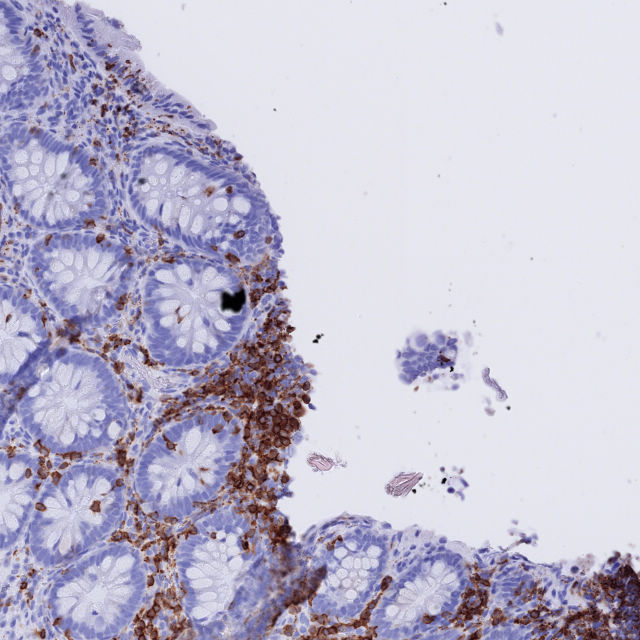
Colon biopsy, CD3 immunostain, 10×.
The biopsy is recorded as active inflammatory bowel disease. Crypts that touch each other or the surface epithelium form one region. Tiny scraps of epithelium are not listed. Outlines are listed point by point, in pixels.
Epithelium makes up about 55% of the tissue, in 13 regions, 8 cut by the border.
Epithelium:
(17, 118) (0, 138) (1, 180) (15, 214) (49, 233) (32, 247) (29, 273) (67, 324) (101, 329) (126, 310) (137, 274) (130, 248) (83, 232) (109, 212) (105, 173) (82, 146)
(0, 0) (0, 112) (29, 112) (50, 94) (43, 48) (24, 16)
(23, 0) (58, 16) (104, 70) (145, 110) (176, 129) (207, 132) (215, 128) (214, 122) (188, 99) (167, 88) (146, 69) (138, 53) (142, 49) (140, 40) (130, 34) (119, 19) (106, 15) (83, 0) (71, 4) (65, 0)
(156, 143) (129, 164) (132, 211) (153, 232) (226, 261) (172, 256) (148, 273) (143, 287) (147, 347) (159, 365) (186, 369) (220, 359) (238, 342) (250, 309) (245, 281) (233, 264) (253, 259) (282, 233) (271, 205) (253, 184) (221, 163)
(0, 285) (0, 387) (15, 389) (21, 424) (60, 458) (109, 449) (129, 429) (121, 381) (101, 357) (55, 347) (47, 313) (20, 286)
(459, 339) (441, 330) (432, 335) (419, 332) (409, 339) (399, 355) (401, 380) (412, 385) (435, 372) (453, 368) (460, 353)
(0, 451) (0, 494) (9, 494) (0, 509) (0, 553) (26, 535) (36, 563) (65, 568) (47, 589) (55, 628) (72, 639) (116, 638) (134, 621) (148, 590) (136, 549) (115, 543) (92, 551) (123, 523) (125, 481) (99, 463) (77, 464) (49, 478) (31, 454)
(231, 413) (194, 411) (147, 446) (135, 484) (153, 519) (175, 524) (194, 518) (229, 482) (244, 449) (243, 429)
(220, 509) (186, 532) (175, 555) (188, 624) (178, 639) (267, 639) (285, 604) (273, 591) (263, 537) (244, 512)
(386, 535) (356, 528) (326, 545) (307, 581) (311, 614) (323, 622) (350, 621) (364, 611) (389, 566) (391, 546)
(465, 558) (450, 549) (421, 556) (373, 614) (371, 627) (380, 639) (463, 639) (452, 630) (429, 630) (451, 619) (470, 590) (471, 570)
(520, 629) (505, 626) (493, 629) (482, 639) (526, 639)
(516, 565) (502, 569) (496, 576) (494, 584) (496, 601) (508, 610) (516, 610) (528, 604) (539, 588) (539, 583) (534, 576)